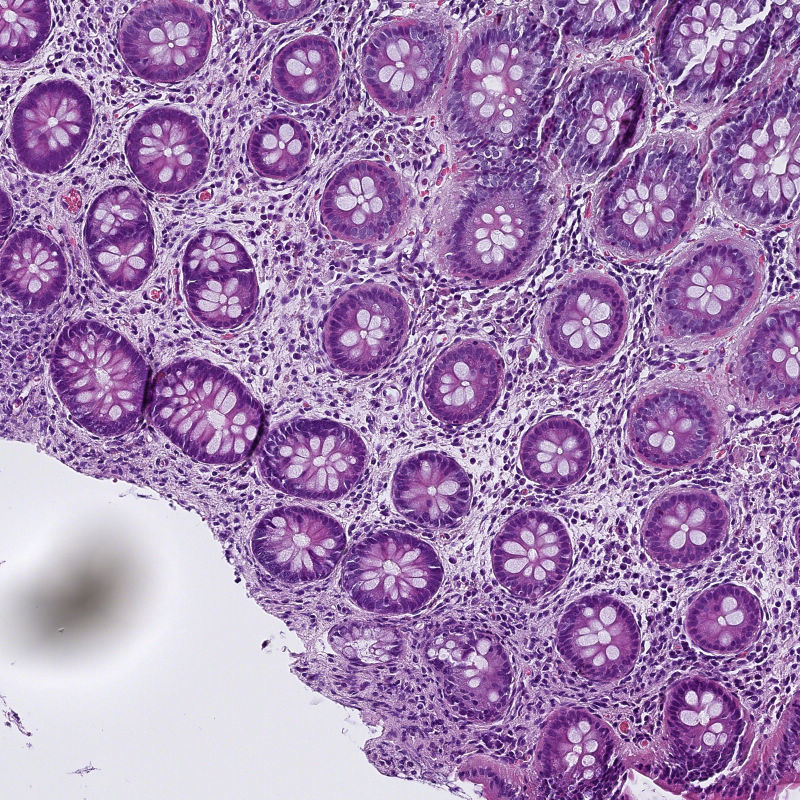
Colon biopsy, H&E, 10×.
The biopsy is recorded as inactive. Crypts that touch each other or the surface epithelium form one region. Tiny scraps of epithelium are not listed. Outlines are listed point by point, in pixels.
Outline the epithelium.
(0, 0) (0, 60) (17, 64) (31, 59) (51, 31) (49, 1)
(67, 79) (40, 83) (13, 114) (11, 138) (15, 152) (27, 168) (40, 174) (58, 171) (81, 151) (93, 125) (94, 110) (89, 97)
(145, 2) (125, 23) (123, 58) (135, 74) (150, 82) (182, 80) (208, 57) (214, 33) (211, 20) (188, 2)
(156, 107) (132, 126) (126, 155) (143, 185) (161, 194) (175, 194) (203, 177) (210, 146) (195, 117) (173, 107)
(245, 0) (261, 19) (270, 23) (293, 21) (310, 11) (316, 0)
(271, 116) (253, 129) (248, 155) (256, 170) (265, 177) (286, 180) (305, 166) (311, 155) (311, 144) (299, 123) (286, 116)
(318, 35) (290, 43) (274, 63) (272, 76) (281, 93) (293, 102) (312, 103) (324, 98) (338, 78) (340, 62) (334, 45)
(799, 0) (669, 2) (655, 50) (683, 102) (706, 105) (724, 97) (768, 50) (793, 67) (774, 91) (722, 126) (711, 154) (682, 135) (662, 136) (621, 160) (647, 105) (647, 80) (627, 65) (587, 74) (561, 94) (541, 127) (556, 97) (559, 35) (522, 9) (462, 36) (447, 21) (394, 21) (365, 46) (362, 76) (375, 100) (398, 115) (421, 112) (438, 92) (455, 144) (476, 165) (470, 192) (445, 228) (446, 255) (459, 277) (496, 285) (520, 274) (546, 237) (554, 188) (544, 155) (551, 149) (571, 176) (597, 183) (601, 243) (630, 254) (662, 253) (678, 243) (694, 219) (707, 163) (718, 200) (734, 218) (756, 225) (797, 208); excluding (725, 30) (726, 35) (717, 46) (712, 46) (703, 60) (699, 60) (694, 66) (687, 70) (686, 66) (697, 54) (697, 52) (692, 49) (692, 43) (694, 41) (702, 41) (706, 44) (709, 40) (707, 36) (708, 32) (717, 32) (720, 29)
(554, 11) (566, 39) (605, 45) (636, 35) (657, 0) (554, 0)
(27, 229) (8, 243) (0, 259) (0, 286) (26, 309) (41, 311) (60, 298) (68, 264) (48, 236)
(1, 187) (0, 187) (0, 247) (3, 237) (6, 234) (13, 218) (13, 208) (8, 195)
(117, 185) (101, 192) (89, 208) (84, 241) (89, 260) (102, 280) (116, 290) (129, 292) (138, 288) (153, 269) (156, 236) (149, 209) (140, 195) (127, 185)
(202, 230) (189, 242) (182, 260) (188, 307) (207, 326) (231, 329) (257, 307) (260, 291) (253, 263) (230, 233)
(346, 165) (324, 191) (320, 203) (323, 219) (333, 234) (350, 242) (387, 244) (406, 215) (408, 197) (399, 177) (381, 163) (360, 160)
(741, 242) (710, 240) (699, 250) (687, 253) (667, 273) (661, 318) (673, 338) (704, 341) (720, 337) (742, 323) (760, 293) (761, 275) (756, 259)
(54, 344) (49, 373) (77, 423) (97, 436) (120, 435) (147, 416) (190, 457) (223, 466) (259, 456) (260, 473) (273, 488) (319, 502) (347, 494) (364, 471) (369, 453) (361, 437) (328, 418) (293, 417) (268, 437) (261, 403) (224, 367) (189, 357) (154, 371) (127, 338) (90, 319) (67, 327)
(387, 286) (362, 286) (349, 293) (330, 314) (325, 340) (327, 352) (339, 369) (350, 374) (369, 374) (400, 352) (408, 331) (409, 310) (404, 299)
(478, 342) (450, 350) (435, 362) (425, 380) (425, 402) (443, 421) (472, 422) (488, 412) (500, 395) (503, 360)
(596, 273) (566, 281) (546, 319) (546, 341) (559, 358) (574, 366) (593, 365) (611, 355) (629, 320) (621, 289)
(797, 307) (768, 308) (740, 343) (733, 387) (757, 405) (777, 407) (799, 400)
(256, 525) (252, 534) (254, 555) (270, 574) (291, 585) (328, 577) (347, 548) (340, 523) (309, 507) (281, 507) (270, 511)
(408, 459) (397, 469) (392, 482) (397, 509) (423, 526) (441, 530) (455, 527) (471, 503) (472, 484) (456, 460) (437, 451)
(523, 511) (511, 517) (496, 537) (492, 568) (513, 595) (535, 600) (561, 586) (573, 562) (573, 548) (557, 518) (544, 511)
(549, 418) (524, 436) (520, 459) (527, 476) (560, 488) (575, 483) (586, 472) (592, 443) (588, 432) (575, 422)
(718, 403) (699, 387) (662, 388) (648, 394) (629, 416) (630, 443) (643, 461) (655, 467) (698, 464) (713, 451) (724, 424)
(707, 492) (667, 494) (652, 507) (644, 538) (654, 559) (677, 568) (704, 560) (719, 547) (729, 524) (728, 512) (721, 500)
(330, 631) (328, 642) (333, 651) (365, 672) (394, 674) (404, 659) (404, 635) (391, 621) (352, 620)
(370, 535) (351, 550) (344, 563) (341, 581) (352, 600) (367, 611) (386, 616) (410, 613) (424, 605) (443, 580) (444, 569) (434, 549) (421, 539) (395, 530)
(437, 628) (422, 642) (420, 653) (443, 679) (453, 709) (479, 724) (498, 719) (508, 706) (514, 675) (506, 650) (482, 630) (461, 625)
(594, 594) (567, 608) (557, 626) (556, 645) (569, 666) (604, 684) (621, 678) (631, 669) (642, 637) (635, 618) (622, 602) (606, 594)
(724, 584) (697, 599) (688, 611) (686, 628) (695, 644) (704, 650) (730, 654) (752, 641) (762, 611) (746, 589)
(799, 692) (761, 746) (753, 744) (738, 701) (718, 684) (692, 677) (669, 697) (656, 750) (635, 752) (603, 720) (579, 708) (560, 709) (546, 724) (531, 771) (472, 758) (457, 775) (486, 799) (633, 799) (623, 784) (634, 772) (686, 799) (774, 799) (799, 787)
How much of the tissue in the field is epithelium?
About 50%.